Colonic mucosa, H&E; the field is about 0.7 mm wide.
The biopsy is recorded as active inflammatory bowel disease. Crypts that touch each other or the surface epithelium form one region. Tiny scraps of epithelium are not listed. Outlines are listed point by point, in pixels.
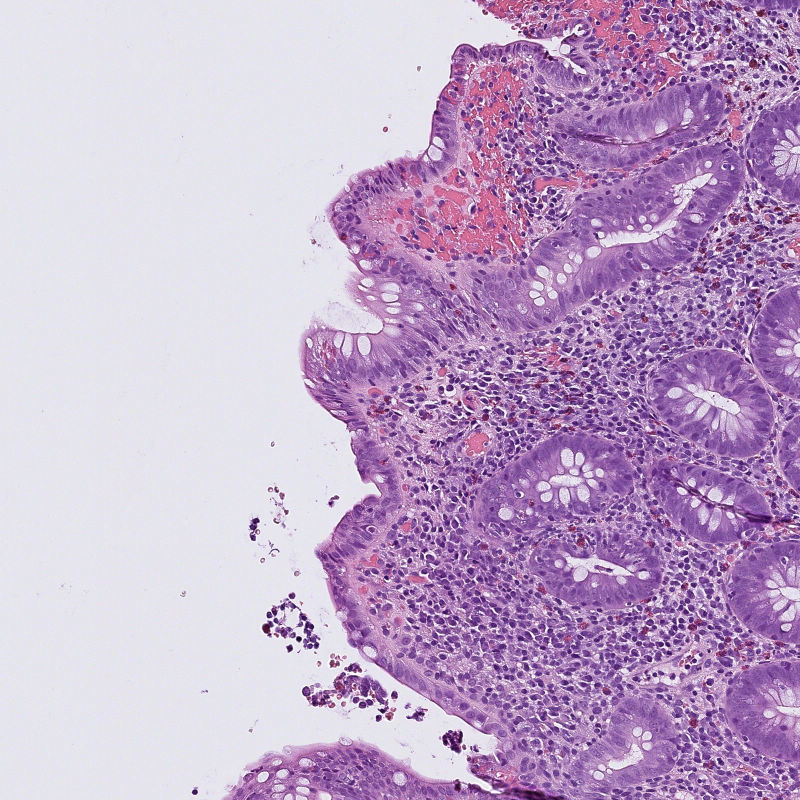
Epithelium:
581,18 544,25 539,32 549,40 560,39 568,48 561,56 525,40 458,48 452,59 451,80 433,113 427,148 415,158 402,157 359,173 329,210 332,226 359,272 352,292 382,327 375,333 354,333 319,326 301,341 302,368 311,382 312,396 346,426 360,477 379,492 369,494 349,511 317,553 347,638 364,659 401,684 496,737 497,749 472,756 467,766 473,775 488,781 491,789 476,783 425,778 376,747 352,741 319,744 290,755 271,754 224,799 554,796 553,785 512,735 454,690 427,680 394,654 365,614 356,574 403,498 395,463 377,441 355,393 406,380 453,343 483,330 514,334 545,329 598,293 617,290 643,274 690,261 702,237 737,198 746,176 743,161 721,145 691,148 620,186 584,193 563,228 545,238 526,263 471,270 468,298 449,291 416,257 383,239 375,222 385,208 407,189 440,178 457,161 460,107 480,64 518,61 523,66 532,65 551,83 569,90 591,83 594,71 583,52 590,43 591,27; excluding 676,222 676,224 673,227 667,229 663,232 660,232 656,238 647,242 622,243 621,244 618,243 610,247 606,247 601,244 602,239 604,239 611,235 619,233 630,233 631,234 633,233 639,233 640,234 649,233 652,230 667,221 675,221
725,96 710,82 684,85 640,104 571,115 557,123 554,136 583,163 628,171 713,131 723,117
734,0 754,8 789,11 799,7 799,0
798,96 761,116 752,131 749,154 763,186 799,205
652,381 650,395 660,416 678,433 725,457 744,458 768,443 775,417 765,388 734,354 693,351 670,363; excluding 688,387 694,386 699,390 716,393 728,400 735,402 740,410 738,413 733,414 721,407 709,403 701,397 696,396
799,285 784,289 768,303 751,345 754,362 764,378 794,398 799,398 799,356 795,353 799,343
636,473 606,440 556,435 485,484 477,524 505,540 544,522 600,513 631,488
652,468 654,495 672,519 697,539 723,545 761,529 769,521 763,497 739,478 673,459 662,459
789,425 782,435 782,441 779,447 779,462 781,464 781,469 790,483 799,492 799,417
529,561 550,593 593,609 614,610 642,601 659,587 663,575 658,554 643,541 597,527 563,532 542,543; excluding 567,558 571,557 575,559 587,560 590,558 596,557 599,560 605,561 623,568 628,571 629,574 628,575 616,575 611,568 596,564 594,566 594,569 591,571 582,566 577,566 576,567 570,565
781,542 746,556 734,567 726,598 755,632 799,645 799,599 781,591 799,591 799,543
662,708 643,697 622,703 614,712 607,735 584,751 570,771 572,790 578,798 608,799 617,790 658,777 673,768 680,740
744,672 726,694 731,726 765,754 799,762 799,715 779,709 799,708 799,662
Epithelium makes up about 40% of the tissue, in 13 regions, 8 cut by the border.